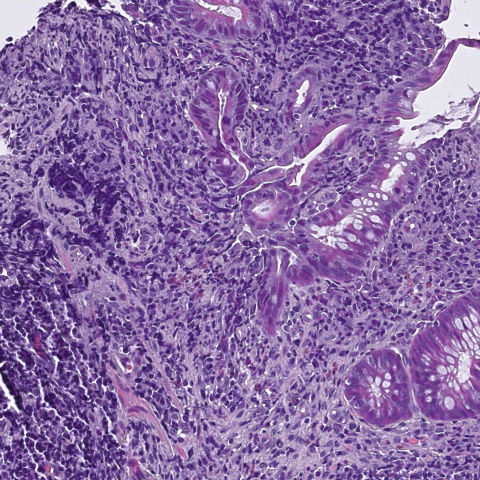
Colon biopsy, H&E, 10×.
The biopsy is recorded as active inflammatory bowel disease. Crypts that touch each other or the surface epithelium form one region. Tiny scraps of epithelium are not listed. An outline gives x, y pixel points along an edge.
Epithelium makes up about 20% of the tissue, in 4 regions, 3 cut by the border.
Epithelium:
172,0 171,14 180,26 214,41 253,38 265,23 264,0
479,33 478,39 452,40 426,69 391,92 379,108 373,159 361,178 338,201 287,231 280,229 323,182 329,164 358,141 365,119 357,112 322,114 269,169 259,169 239,140 249,105 239,75 216,68 201,78 190,115 211,149 211,169 237,193 251,229 273,233 266,245 267,266 255,282 258,322 266,333 276,332 292,287 319,279 347,282 362,273 393,218 415,198 433,156 446,144 467,140 479,154 479,123 465,123 421,145 399,142 404,133 400,120 416,116 418,94 441,78 459,45 479,48; excluding 343,126 344,129 334,139 331,140 326,147 308,164 305,172 301,177 300,184 296,185 294,182 296,180 297,174 301,170 302,166 300,164 295,164 294,162 305,158 321,144 322,141 329,133 340,126
313,65 301,68 290,80 283,108 283,124 287,128 297,121 308,107 321,81 320,74
479,286 421,332 405,357 379,349 350,371 344,393 365,422 383,427 407,419 414,399 438,421 479,415